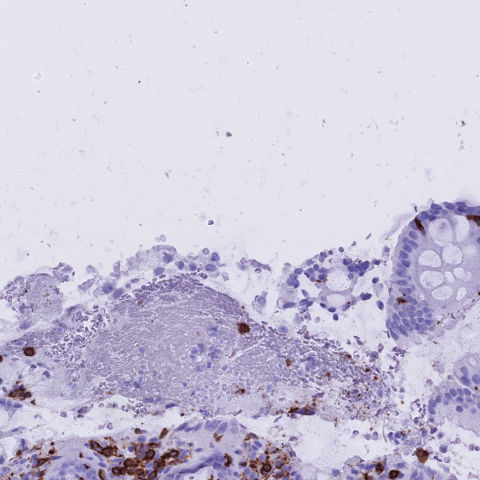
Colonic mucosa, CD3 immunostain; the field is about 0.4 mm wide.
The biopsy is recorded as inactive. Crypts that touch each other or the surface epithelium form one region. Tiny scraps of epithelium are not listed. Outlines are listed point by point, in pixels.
Epithelium makes up about 20% of the tissue, in 7 regions, 7 cut by the border.
Epithelium:
479,203 433,203 399,236 384,322 397,347 443,339 479,304
465,351 424,405 434,425 448,422 479,437 479,351
0,394 0,466 4,466 9,461 6,439 12,437 15,440 11,454 16,457 25,454 29,445 29,439 27,436 27,426 18,423 21,420 24,407 11,398
48,479 105,479 93,464 81,456 70,454 63,457
243,425 233,417 215,415 176,424 172,435 193,446 196,462 179,467 167,479 233,479 232,458 244,441
291,459 289,479 344,479 340,472 330,467 314,467 297,455
407,479 458,479 456,477 447,474 430,465 422,465 420,467 414,469 409,474